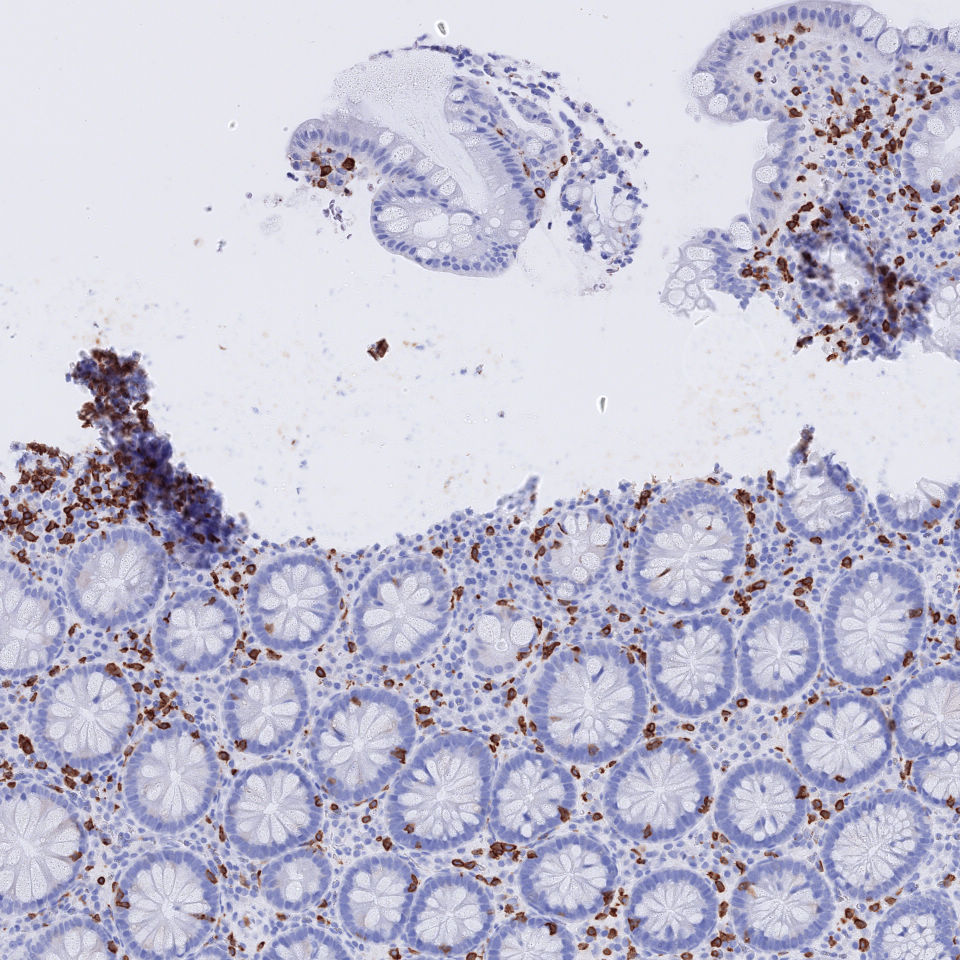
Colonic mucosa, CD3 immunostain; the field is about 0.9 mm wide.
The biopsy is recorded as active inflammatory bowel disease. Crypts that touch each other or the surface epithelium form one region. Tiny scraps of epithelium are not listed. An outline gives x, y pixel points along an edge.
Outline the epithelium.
292,132 287,146 292,160 344,151 383,182 369,217 382,247 425,269 494,277 518,261 520,245 543,217 544,197 535,180 558,167 565,152 562,130 536,101 515,93 508,103 526,122 547,128 548,138 519,127 484,82 456,73 448,79 442,115 447,124 461,127 452,135 483,180 486,201 480,213 470,207 459,182 416,142 359,106 306,120; excluding 447,216 448,227 446,231 440,236 424,237 421,235 420,232 414,232 415,225 419,222 427,220 430,213 433,216 437,215 437,209 439,209 441,213
561,114 571,131 570,151 577,155 570,164 574,169 563,175 558,196 562,210 570,213 566,223 570,238 586,254 597,243 599,257 608,266 624,268 633,262 632,256 642,240 639,226 643,217 636,211 645,205 640,191 598,138 586,139 573,121; excluding 610,174 615,176 615,183 611,186 611,196 609,202 610,215 602,217 599,213 597,195 593,190 593,186 598,180 604,180 607,175
959,25 937,29 918,24 902,30 890,26 885,15 866,3 797,0 742,16 717,37 690,73 690,92 699,114 728,125 750,118 769,120 766,143 774,148 753,167 750,213 736,215 727,229 706,228 681,246 661,302 679,315 688,316 694,308 715,311 715,304 701,286 703,279 711,283 708,289 731,294 743,310 757,293 739,272 738,264 779,222 803,128 794,111 778,105 743,79 741,64 753,46 785,33 818,34 849,42 891,67 920,57 959,60
959,87 926,105 905,137 902,168 906,184 915,198 926,203 959,190 959,145 941,157 939,138 929,127 935,119 948,128 951,126 951,114 959,115
809,233 799,246 800,297 814,320 845,321 874,295 877,269 864,246 845,229
958,263 935,271 909,298 900,337 905,342 918,339 925,351 937,350 959,362 959,334 947,329 934,332 928,317 934,309 942,320 949,317 951,326 959,325
597,507 565,512 541,550 542,580 561,604 592,591 611,573 618,530 613,517
704,479 655,504 634,546 636,592 663,611 695,611 719,602 745,556 744,509
803,440 790,456 788,473 776,483 777,505 796,534 814,543 832,542 860,520 864,499 845,469 827,455 817,459
959,483 955,481 945,484 924,480 927,486 934,484 942,490 939,497 930,494 920,482 917,489 925,498 924,501 917,495 903,500 894,499 888,491 882,490 876,496 876,504 884,520 895,529 906,532 927,529 942,520 959,499
0,547 0,676 22,680 44,672 61,654 69,619 56,593
140,528 106,529 81,542 70,556 64,585 69,604 85,624 113,631 156,607 166,583 166,555; excluding 129,565 129,574 121,585 117,587 106,588 99,587 99,584 104,576 104,570 106,568 110,568 113,572 117,573 123,564
212,590 197,587 179,593 156,620 154,649 160,660 178,673 198,674 215,668 238,639 235,610
313,554 282,556 263,566 249,583 247,611 264,646 308,652 333,630 342,590 327,562
430,556 387,565 362,591 352,611 352,632 368,660 412,662 426,655 447,629 451,586
524,610 502,606 477,614 469,627 467,653 474,671 489,677 507,674 532,654 542,629
925,586 901,563 867,562 833,586 820,626 788,600 762,608 743,630 738,658 726,620 680,619 651,642 650,681 662,702 687,718 722,706 737,677 755,699 783,702 815,676 821,654 844,682 878,685 917,654 927,620
110,664 75,665 40,692 31,735 40,753 63,771 91,771 111,761 134,732 139,712 134,690
181,719 151,729 138,742 123,779 126,805 139,823 158,833 175,834 199,820 222,777 210,741
286,665 259,664 229,683 222,718 241,751 254,755 275,752 302,730 309,694 300,674
264,763 245,770 234,783 225,805 224,828 241,854 273,860 261,880 266,900 278,909 299,911 319,901 332,878 329,860 313,844 323,818 322,802 294,764
307,744 312,771 338,802 360,803 392,781 387,826 394,840 414,850 451,850 485,827 504,841 525,843 564,823 578,799 571,774 539,753 519,752 495,774 490,749 472,734 443,733 412,754 414,714 406,700 384,689 357,688 335,698; excluding 387,717 387,719 384,722 381,728 372,736 367,737 364,739 364,743 361,750 356,751 353,749 346,759 339,762 334,762 333,761 335,755 340,750 353,747 354,739 356,737 359,737 360,738 362,735 361,734 361,728 363,723 367,718 370,719 370,721 372,724 375,724 376,721 381,716 386,716
561,650 532,684 527,714 536,737 575,764 598,765 622,757 602,798 605,814 627,837 658,843 693,828 712,799 711,766 704,754 680,738 659,738 626,752 648,714 647,691 633,656 604,641
959,669 936,667 911,680 889,717 856,694 818,703 789,734 793,767 758,758 728,775 714,805 718,827 748,849 783,843 805,820 806,782 832,793 855,789 883,770 895,740 922,800 899,790 873,794 833,821 821,849 826,874 846,896 872,902 888,894 931,847 923,802 959,809
39,784 0,787 0,914 35,911 67,892 88,849 74,804; excluding 36,809 36,824 38,826 45,826 48,823 52,824 45,832 40,833 34,830 28,837 28,840 32,843 35,841 40,842 39,853 29,860 26,860 21,855 15,862 10,862 9,856 12,850 9,848 3,849 2,845 7,842 9,834 17,831 20,810 22,808 29,811
125,872 113,899 114,919 134,957 232,959 221,948 204,945 218,915 220,895 216,879 201,859 185,850 162,849 148,853; excluding 155,867 160,869 159,872 162,877 165,875 166,869 171,870 173,879 175,881 178,881 181,883 180,885 181,888 189,896 191,896 195,890 198,890 200,892 200,894 196,900 187,901 185,899 174,900 171,903 172,904 171,908 175,912 177,912 178,914 174,915 171,919 169,919 164,915 162,910 163,903 161,901 155,899 152,896 153,893 156,893 159,891 158,884 153,874 153,869
344,877 338,910 345,928 366,943 402,939 427,954 405,959 465,954 487,937 495,919 485,888 461,872 422,883 402,859 378,854 358,861
607,849 592,838 570,834 531,852 518,871 518,885 526,903 545,916 507,920 489,939 487,959 574,959 574,938 554,918 578,922 609,903 618,870
688,869 661,869 632,890 624,919 644,948 658,954 691,950 714,929 719,900 707,881
802,860 763,861 733,890 729,915 741,938 754,948 793,951 811,944 830,927 836,910 831,890 815,868
951,902 931,891 899,903 874,930 872,958 959,959 957,915
118,948 97,921 76,916 46,929 12,959 118,959
262,959 352,959 339,940 311,925 280,936
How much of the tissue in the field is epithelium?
About 55%.